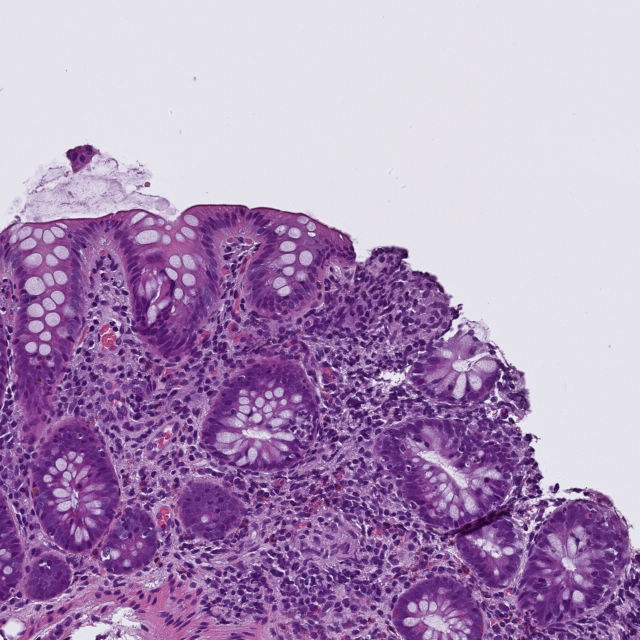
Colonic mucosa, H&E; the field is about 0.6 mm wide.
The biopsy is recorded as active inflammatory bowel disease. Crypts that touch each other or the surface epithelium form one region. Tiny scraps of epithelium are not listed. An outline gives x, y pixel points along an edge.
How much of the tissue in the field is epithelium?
About 40%.
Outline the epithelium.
352,240 304,213 200,204 175,219 134,207 98,217 11,224 0,232 0,274 13,277 18,297 13,346 23,434 33,441 43,430 54,389 82,332 87,268 95,251 108,248 118,255 136,332 157,354 173,360 193,348 198,329 219,303 226,239 245,236 255,243 244,294 261,313 283,317 315,300 330,267 355,262
0,310 0,411 3,396 8,382 9,368 8,345 3,329 3,321
297,364 262,361 224,386 202,425 202,443 212,457 259,473 290,468 314,438 317,402
471,331 458,331 449,339 431,343 414,364 410,378 432,400 455,405 473,403 485,396 500,378 503,363 493,348
0,490 1,603 6,600 12,591 18,586 24,573 25,555 10,507
68,420 43,445 32,470 39,520 57,544 77,554 108,533 100,565 130,575 153,561 159,545 155,523 141,509 129,508 109,528 121,498 109,454 89,424
191,482 178,501 181,521 206,540 222,538 239,521 241,506 238,500 211,481
387,430 375,452 417,515 454,529 460,554 487,585 512,580 523,547 514,526 489,511 511,488 516,452 456,421 414,419
609,508 570,501 537,535 518,602 539,624 580,616 612,593 628,562 630,540
54,555 41,557 28,572 25,592 42,602 62,594 71,582 70,569 62,559
394,610 394,623 405,639 482,639 485,621 475,599 450,577 419,583 400,598